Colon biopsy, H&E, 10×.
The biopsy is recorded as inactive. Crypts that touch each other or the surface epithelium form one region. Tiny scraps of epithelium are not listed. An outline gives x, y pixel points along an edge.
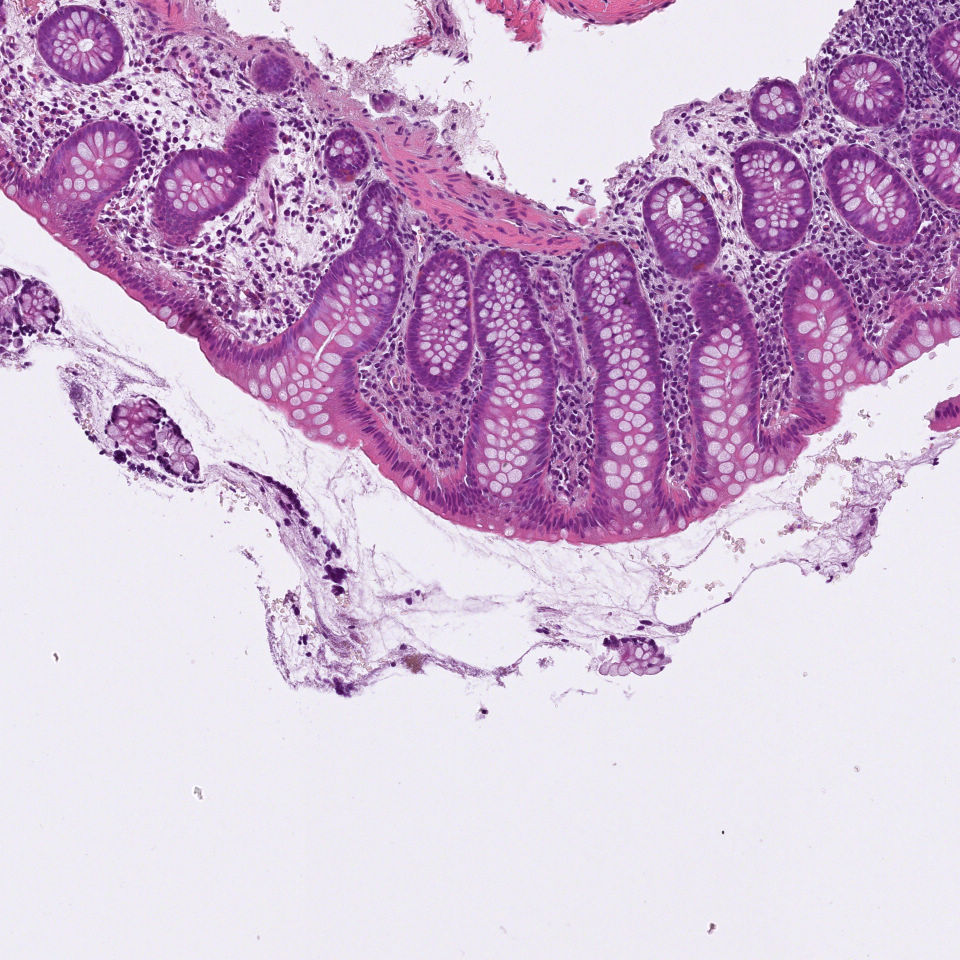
Epithelium:
0,135 4,195 169,329 194,338 220,375 278,410 309,440 360,450 402,494 437,516 512,541 603,546 684,531 752,484 788,472 810,436 837,422 847,391 881,383 959,337 959,265 944,300 911,307 875,348 866,342 839,279 823,261 803,256 790,271 783,298 795,373 792,405 778,425 765,425 753,315 735,285 706,272 721,249 714,209 688,180 666,178 646,195 644,222 672,275 700,277 691,297 700,334 689,359 694,449 688,481 682,488 667,482 659,334 634,259 616,241 589,250 572,284 596,371 591,486 583,493 548,484 559,362 519,255 491,250 472,276 462,255 445,250 420,270 405,336 416,378 442,393 466,376 476,343 483,356 461,466 442,475 390,432 362,399 359,363 391,326 407,258 396,240 406,198 401,189 377,181 358,205 360,231 306,312 270,342 247,342 189,287 147,257 121,250 99,226 103,206 142,162 132,128 115,120 87,125 38,173 23,166
60,8 37,33 37,48 50,68 81,85 95,85 115,74 125,59 125,43 115,23 87,5
271,114 244,112 220,148 182,151 163,169 151,201 152,223 163,240 185,246 206,222 247,195 277,148 278,128
270,52 255,63 251,77 258,87 268,93 277,94 287,89 295,70 287,58
765,81 750,99 750,113 757,124 769,132 790,134 798,128 803,117 804,102 791,82 785,79
844,59 827,80 834,105 842,115 864,126 885,128 894,124 906,102 898,70 872,55
924,128 911,142 914,170 934,196 959,210 959,133 949,128
948,24 935,34 929,45 927,56 937,72 959,89 959,21
350,128 333,132 324,149 324,164 330,176 343,184 364,171 371,160 363,136
748,142 733,159 742,189 746,233 764,251 788,250 802,239 813,215 811,181 798,158 769,141
833,151 826,162 825,180 839,214 878,243 896,246 907,242 919,227 921,212 916,195 903,177 865,147 841,146
1,270 0,332 13,327 45,332 57,323 61,307 44,283 23,278 12,269
111,408 114,448 129,447 135,455 155,461 177,478 188,481 199,475 200,463 190,441 157,402 150,398 130,399
959,394 940,403 929,417 931,429 935,431 948,431 959,427
598,672 604,676 630,672 639,676 657,674 664,668 667,659 663,649 652,639 638,635 612,635 603,644 609,651 617,652 618,660 602,663
Epithelium makes up about 45% of the tissue, in 15 regions, 5 cut by the border.